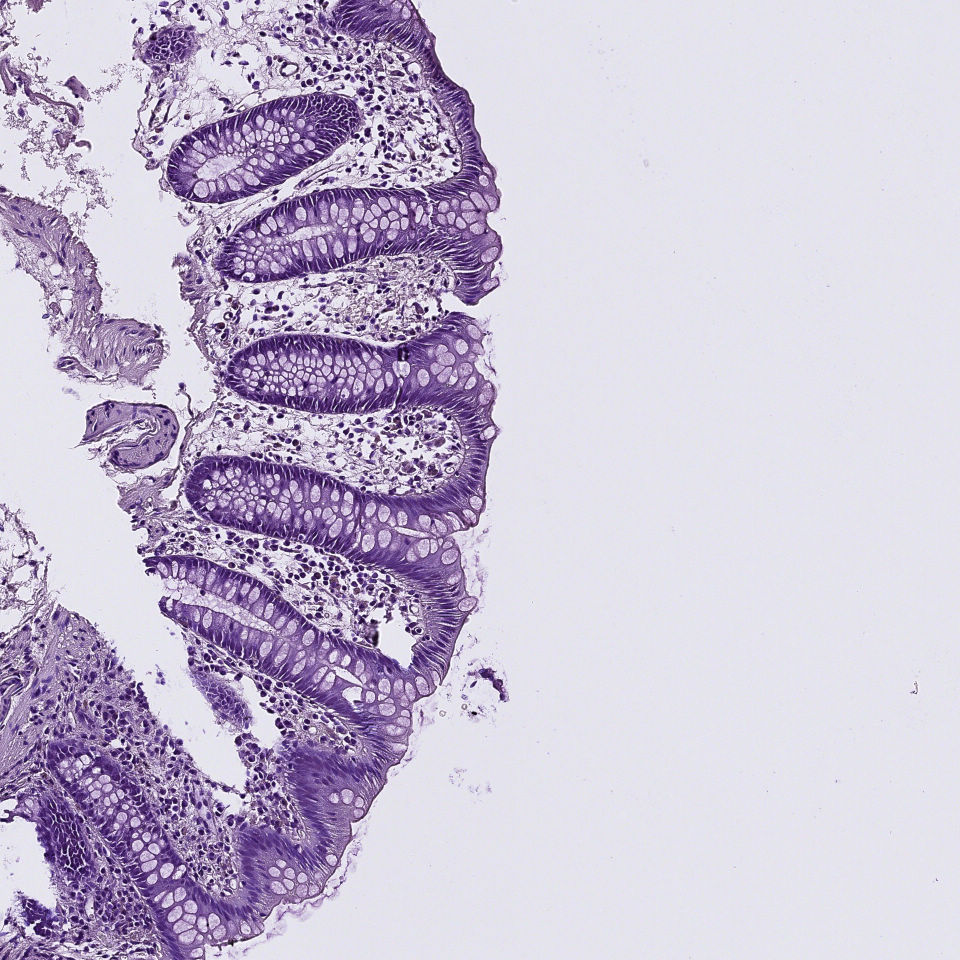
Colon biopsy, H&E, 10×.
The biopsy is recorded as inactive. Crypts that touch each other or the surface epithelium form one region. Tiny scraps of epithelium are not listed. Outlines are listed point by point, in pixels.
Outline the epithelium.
(146, 47) (146, 56) (149, 60) (159, 64) (183, 60) (196, 50) (193, 37) (178, 27) (165, 27) (154, 33)
(362, 113) (336, 93) (284, 96) (185, 136) (166, 175) (176, 194) (200, 204) (248, 198) (329, 158) (359, 129)
(340, 0) (332, 12) (339, 31) (391, 44) (419, 67) (451, 126) (460, 168) (422, 190) (347, 186) (297, 196) (226, 238) (214, 266) (228, 280) (263, 285) (323, 275) (357, 261) (438, 254) (450, 263) (458, 299) (475, 306) (497, 288) (502, 244) (488, 222) (500, 193) (474, 106) (444, 71) (434, 37) (411, 0)
(456, 311) (438, 329) (395, 347) (281, 334) (253, 343) (229, 363) (226, 384) (264, 405) (336, 416) (393, 406) (441, 408) (459, 429) (464, 456) (427, 495) (361, 491) (314, 468) (246, 456) (208, 456) (192, 472) (185, 495) (199, 516) (390, 570) (419, 590) (426, 632) (404, 667) (322, 631) (246, 573) (193, 555) (147, 562) (153, 575) (195, 587) (263, 623) (178, 599) (160, 604) (176, 623) (333, 710) (355, 729) (361, 748) (344, 754) (298, 746) (284, 755) (282, 771) (304, 836) (294, 841) (242, 825) (234, 840) (237, 888) (221, 897) (191, 877) (140, 786) (83, 742) (53, 742) (49, 770) (131, 876) (159, 930) (159, 950) (132, 959) (206, 959) (209, 947) (251, 938) (291, 892) (297, 901) (312, 899) (313, 889) (323, 890) (339, 867) (353, 825) (403, 758) (414, 705) (446, 676) (469, 615) (454, 534) (474, 527) (485, 511) (498, 436) (496, 391) (476, 366) (483, 338) (472, 334) (478, 324)
(196, 672) (195, 681) (213, 709) (222, 718) (238, 726) (248, 726) (252, 716) (238, 693) (227, 682) (210, 674)
(48, 795) (38, 816) (45, 857) (62, 879) (75, 887) (87, 887) (93, 880) (89, 844) (72, 808) (62, 798)
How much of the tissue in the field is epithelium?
About 40%.